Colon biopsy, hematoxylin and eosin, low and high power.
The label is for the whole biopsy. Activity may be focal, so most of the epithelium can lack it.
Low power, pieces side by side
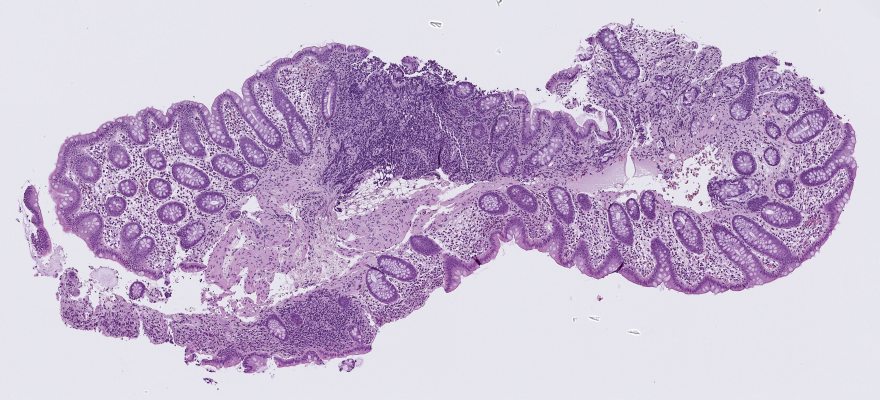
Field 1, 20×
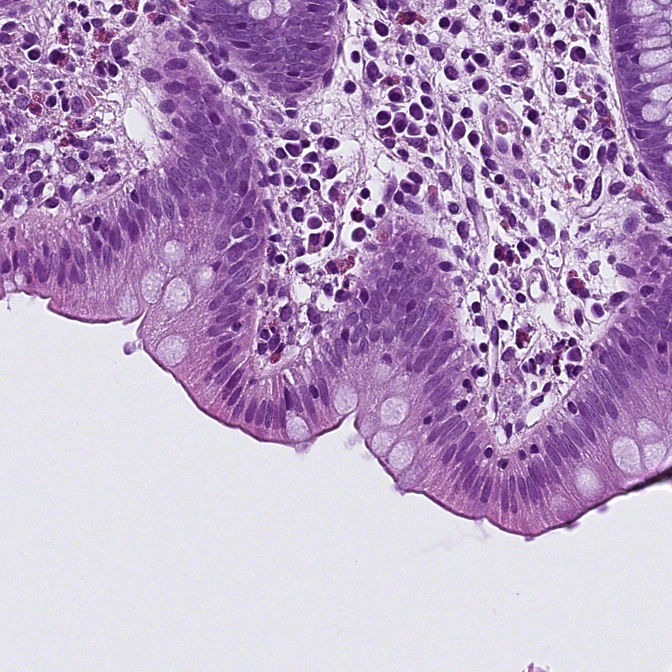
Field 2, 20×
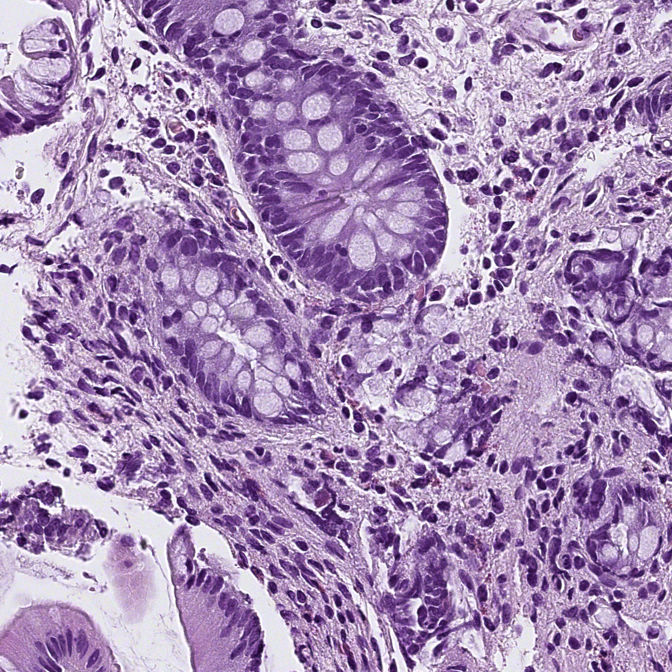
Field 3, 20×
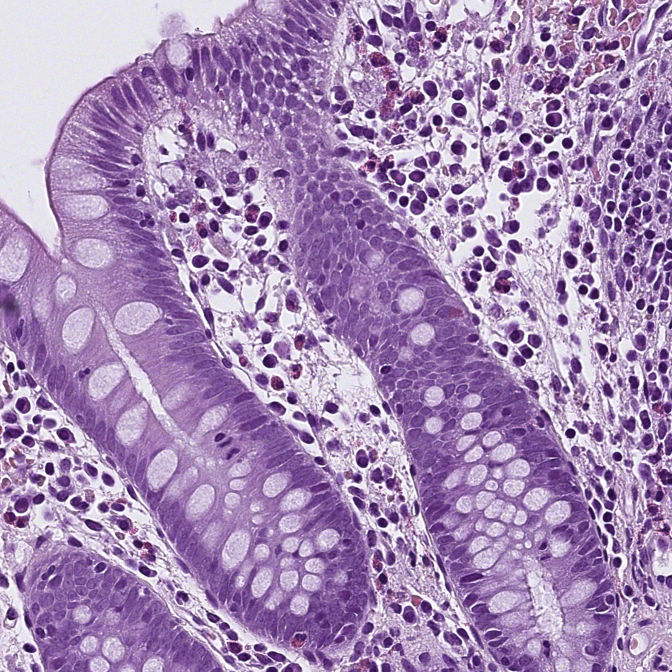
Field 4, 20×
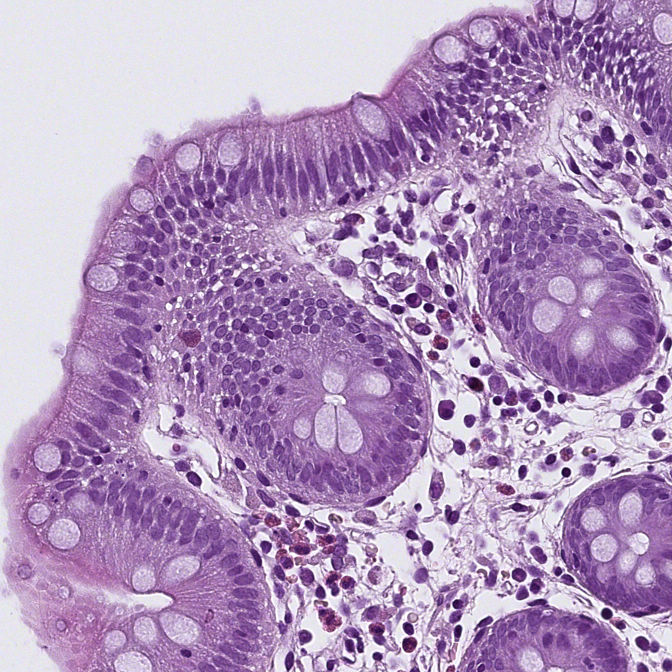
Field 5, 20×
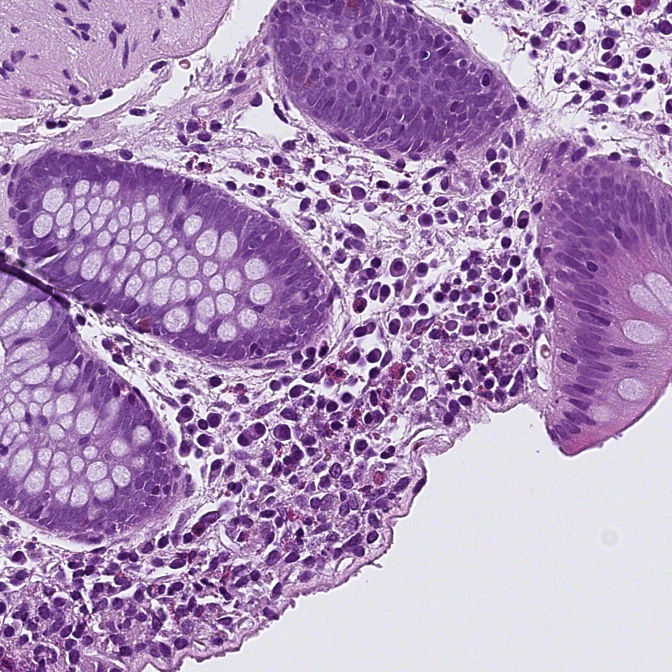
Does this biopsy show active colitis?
No active colitis: no neutrophils within the epithelium.